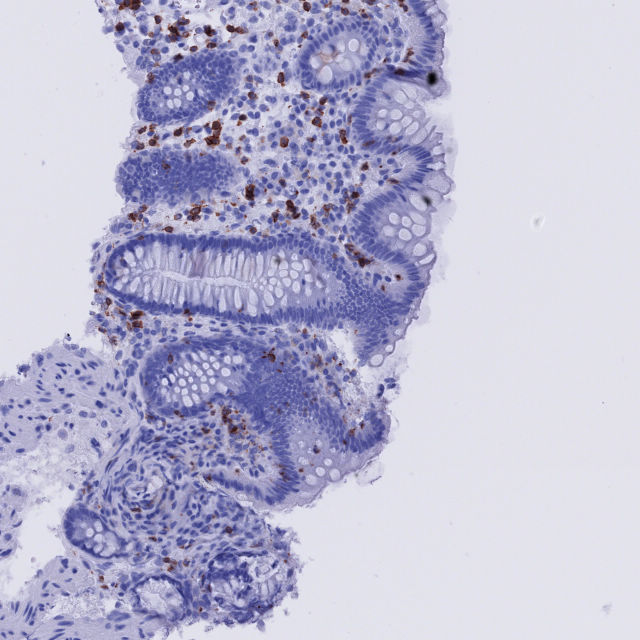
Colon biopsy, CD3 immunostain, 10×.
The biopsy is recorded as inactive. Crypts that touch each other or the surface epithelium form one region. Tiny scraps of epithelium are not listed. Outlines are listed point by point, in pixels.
Epithelium:
446,0 397,0 410,31 400,63 377,73 350,115 363,150 404,165 351,223 363,250 394,272 392,284 368,279 338,248 306,233 157,233 126,241 108,257 104,287 153,314 342,331 358,364 379,371 431,283 433,225 455,185 454,149 427,111 447,93
239,61 231,53 211,51 157,67 148,74 136,95 136,110 154,125 199,120 228,97 238,84
378,24 358,16 323,29 297,60 295,73 302,85 314,92 342,92 362,80 376,63 384,41
116,176 128,203 175,206 233,186 240,170 233,158 216,151 162,149 126,158
140,375 147,404 161,415 195,418 228,402 249,417 269,444 270,475 251,480 216,471 205,480 217,492 257,509 283,510 312,501 378,455 391,430 381,401 353,416 326,396 290,355 242,337 200,336 168,344 148,358
66,513 63,534 71,545 93,559 125,564 143,554 139,539 105,515 84,505 73,506
125,585 134,611 149,622 175,628 195,614 191,586 168,574 135,573
267,550 235,549 216,557 201,580 202,599 244,623 254,623 277,608 295,583 294,569
Epithelium makes up about 45% of the tissue, in 8 regions, 1 cut by the border.